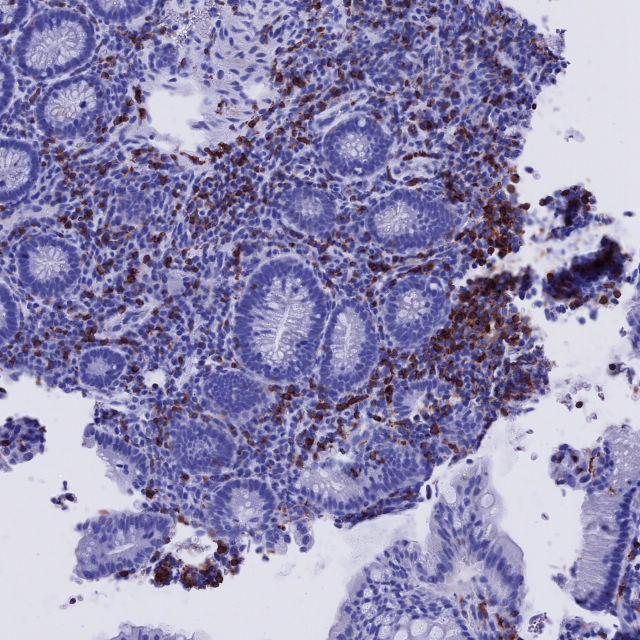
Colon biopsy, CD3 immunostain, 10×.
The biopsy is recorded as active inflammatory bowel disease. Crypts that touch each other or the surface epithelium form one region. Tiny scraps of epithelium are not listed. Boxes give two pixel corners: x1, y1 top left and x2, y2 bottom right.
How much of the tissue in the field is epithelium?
About 30%.
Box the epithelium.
x1=0 y1=59 x2=14 y2=114
x1=0 y1=0 x2=28 y2=37
x1=14 y1=10 x2=96 y2=79
x1=36 y1=76 x2=107 y2=138
x1=87 y1=0 x2=153 y2=22
x1=324 y1=115 x2=392 y2=178
x1=0 y1=139 x2=41 y2=202
x1=18 y1=235 x2=82 y2=299
x1=280 y1=186 x2=336 y2=232
x1=367 y1=190 x2=459 y2=252
x1=0 y1=282 x2=18 y2=346
x1=79 y1=349 x2=126 y2=390
x1=205 y1=372 x2=269 y2=417
x1=234 y1=258 x2=380 y2=397
x1=384 y1=275 x2=447 y2=345
x1=392 y1=379 x2=455 y2=421
x1=627 y1=264 x2=639 y2=357
x1=82 y1=426 x2=150 y2=490
x1=170 y1=424 x2=234 y2=472
x1=207 y1=479 x2=315 y2=555
x1=291 y1=442 x2=425 y2=513
x1=326 y1=461 x2=529 y2=639
x1=568 y1=426 x2=639 y2=612
x1=75 y1=512 x2=173 y2=580
x1=109 y1=625 x2=200 y2=639